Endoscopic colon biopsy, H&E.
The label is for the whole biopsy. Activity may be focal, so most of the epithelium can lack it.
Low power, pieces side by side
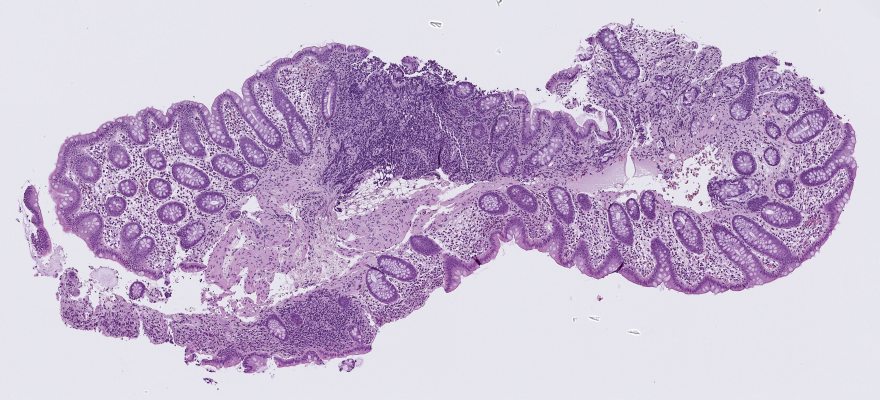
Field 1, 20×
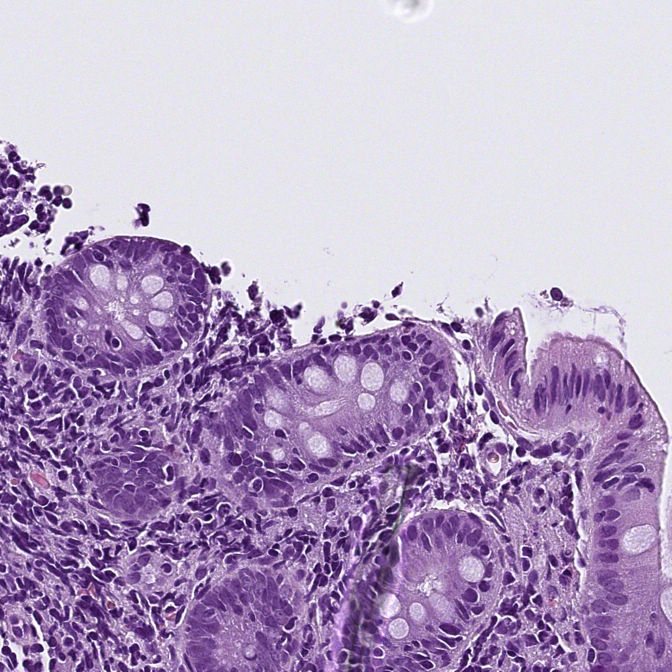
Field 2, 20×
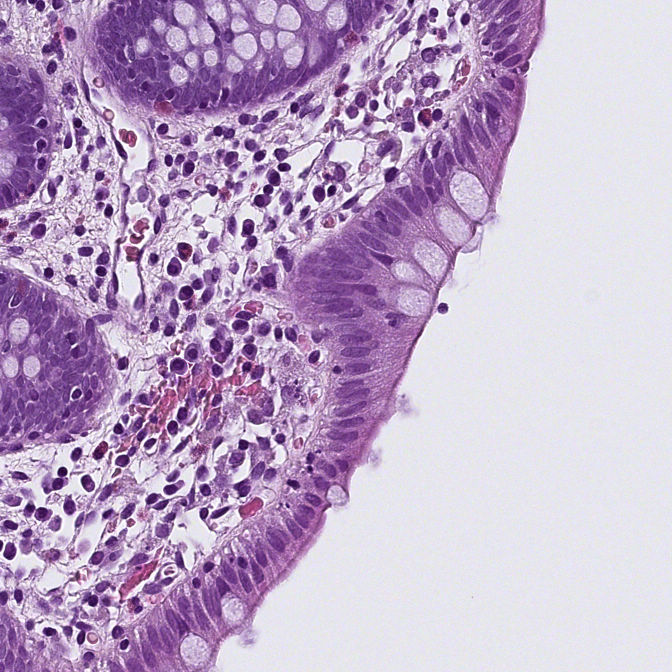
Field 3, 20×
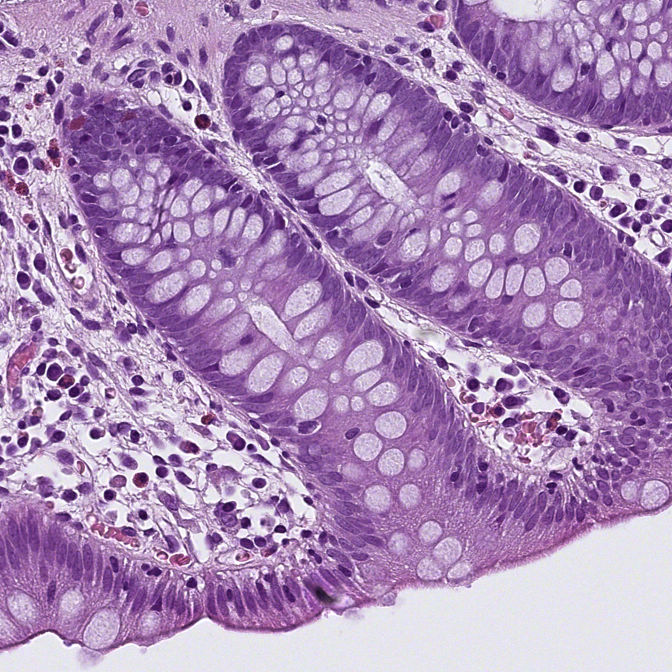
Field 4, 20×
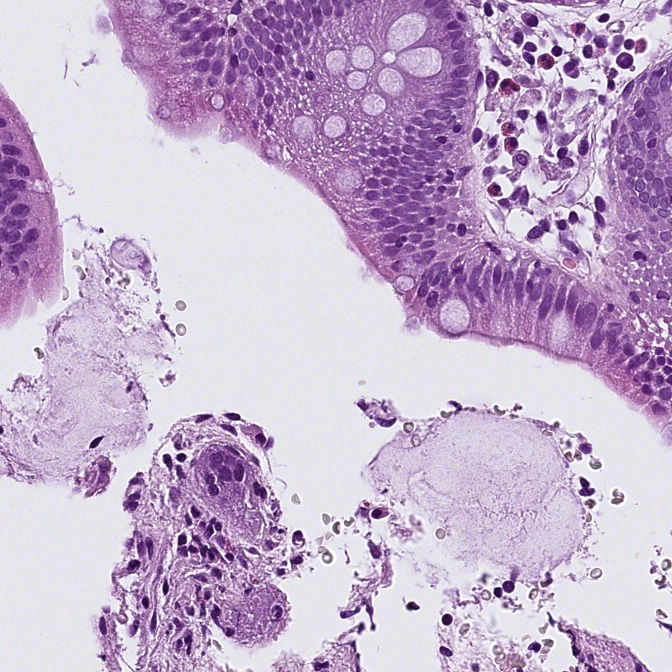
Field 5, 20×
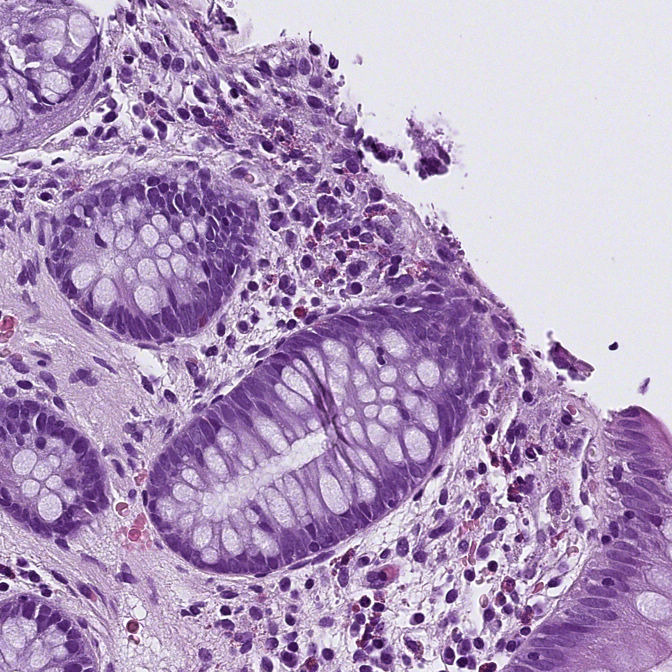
Inactive: the epithelium is free of neutrophils.